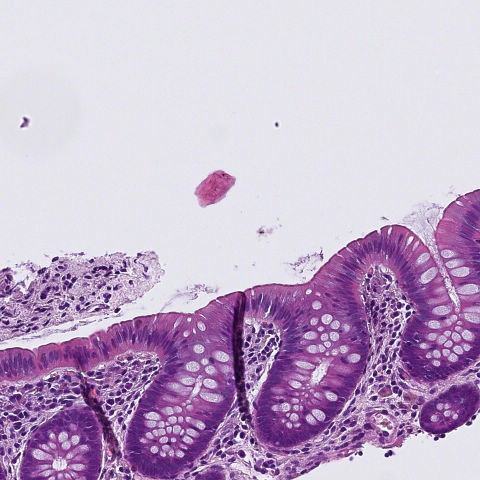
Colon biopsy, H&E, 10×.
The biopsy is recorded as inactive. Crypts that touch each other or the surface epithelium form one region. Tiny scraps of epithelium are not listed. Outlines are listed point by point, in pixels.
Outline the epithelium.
479,189 443,210 432,245 404,226 386,226 351,241 306,283 255,286 193,313 161,311 86,337 0,350 0,383 86,371 127,352 154,354 161,367 129,425 125,452 135,471 166,479 208,448 245,372 246,324 270,322 281,343 255,405 255,428 276,449 298,446 331,424 366,371 372,346 361,285 372,268 390,270 413,305 400,351 410,378 431,385 479,359
94,416 82,408 68,409 37,428 27,442 20,479 97,479 103,452
477,388 461,384 429,401 420,413 420,422 425,431 441,436 466,423 479,407
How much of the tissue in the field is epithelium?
About 55%.